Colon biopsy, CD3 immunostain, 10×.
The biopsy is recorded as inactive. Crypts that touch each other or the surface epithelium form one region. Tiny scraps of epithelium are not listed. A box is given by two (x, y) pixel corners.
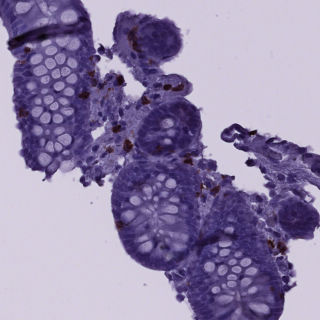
Epithelium makes up about 60% of the tissue, in 4 regions, 3 cut by the border.
Epithelium:
(0, 0)-(95, 175)
(111, 99)-(283, 319)
(136, 20)-(182, 58)
(274, 202)-(318, 238)